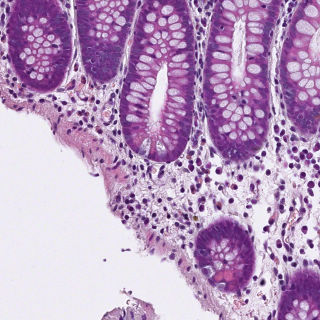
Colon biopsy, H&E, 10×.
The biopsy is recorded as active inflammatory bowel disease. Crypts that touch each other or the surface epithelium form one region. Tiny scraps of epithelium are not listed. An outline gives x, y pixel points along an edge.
Epithelium:
(16, 0) (7, 25) (10, 62) (25, 85) (49, 92) (63, 82) (72, 60) (67, 17) (56, 0)
(74, 0) (81, 60) (93, 80) (104, 84) (117, 75) (134, 30) (119, 103) (127, 145) (149, 161) (177, 159) (193, 129) (197, 89) (187, 0) (144, 0) (137, 19) (137, 0); excluding (165, 64) (167, 66) (167, 89) (164, 105) (159, 113) (159, 119) (153, 122) (151, 116) (151, 98) (158, 72)
(283, 0) (215, 3) (203, 92) (210, 137) (234, 163) (251, 158) (270, 132) (270, 60); excluding (239, 20) (243, 21) (245, 24) (243, 31) (245, 40) (244, 48) (245, 60) (243, 76) (240, 79) (237, 79) (233, 76) (234, 68) (233, 41) (235, 24)
(319, 0) (302, 0) (279, 62) (287, 114) (305, 134) (313, 133) (319, 124)
(224, 218) (198, 235) (194, 257) (211, 286) (224, 293) (236, 293) (249, 283) (257, 257) (254, 243) (246, 230) (237, 222)
(317, 273) (302, 269) (290, 278) (278, 306) (277, 319) (319, 319)
Epithelium makes up about 50% of the tissue, in 6 regions, 5 cut by the border.